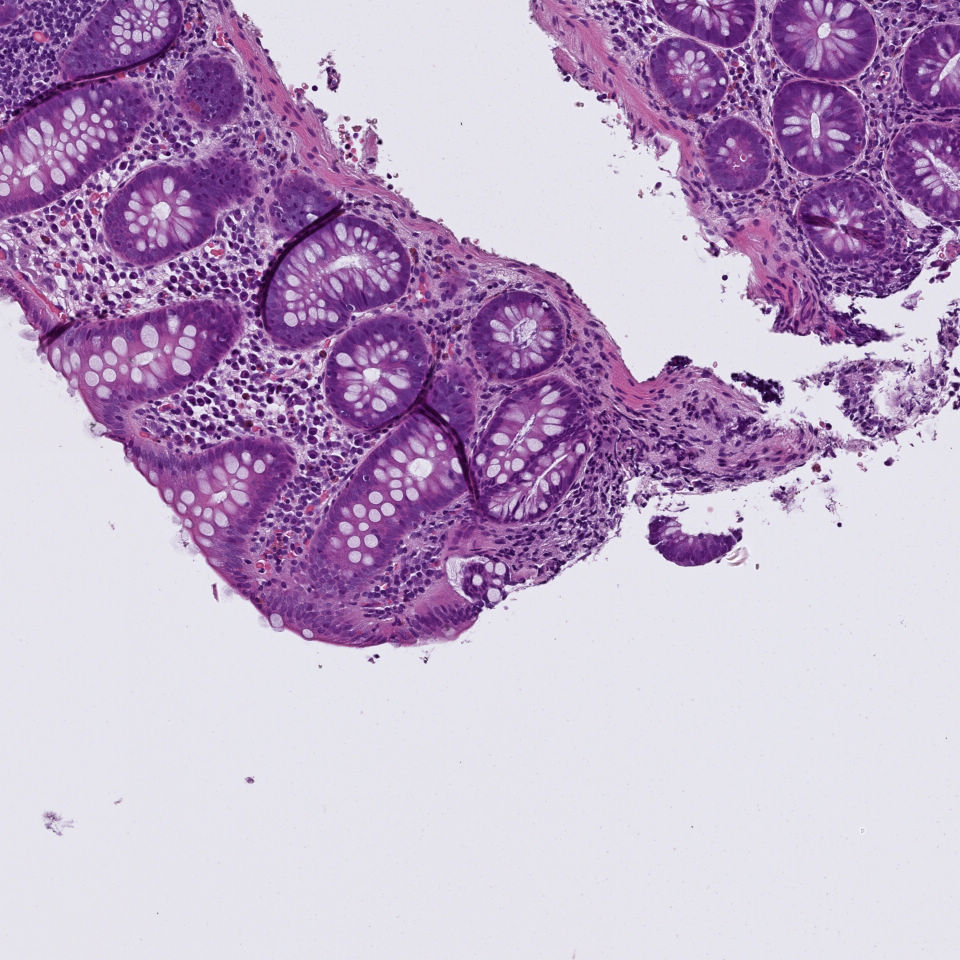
Colon biopsy, H&E, 10×.
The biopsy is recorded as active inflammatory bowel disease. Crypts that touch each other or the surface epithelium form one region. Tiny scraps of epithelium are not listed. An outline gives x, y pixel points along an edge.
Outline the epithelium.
178,0 110,0 62,59 79,86 0,130 0,221 79,188 134,141 149,105 104,77 168,53 184,24
204,57 182,66 178,72 176,95 179,105 188,116 211,130 236,118 241,112 245,94 235,69 226,60
665,40 649,64 658,93 670,106 684,114 697,116 707,113 727,92 729,77 726,69 711,50 690,39
653,0 668,25 722,47 743,42 757,17 755,0
731,118 708,135 702,148 702,158 719,187 744,193 758,187 766,179 770,157 760,132 747,121
777,4 771,20 772,40 780,57 794,70 842,81 859,74 872,58 876,26 857,0 782,0
791,82 777,95 773,107 774,131 789,162 812,176 827,175 850,164 862,150 866,136 857,100 839,86 809,80
910,127 891,148 888,174 893,186 914,206 959,221 959,130 933,124
934,26 907,50 903,80 918,102 934,108 959,105 959,26
230,141 183,166 146,169 121,189 103,218 111,248 127,261 152,266 204,243 218,213 250,199 258,186 251,166 233,158
293,174 275,188 269,207 286,242 264,277 261,314 273,340 300,351 355,313 393,303 406,291 412,266 392,232 343,214 330,192
808,193 798,217 811,242 836,263 868,262 885,248 887,230 880,198 872,187 843,180
0,264 0,299 18,304 37,354 81,395 103,435 122,446 126,460 158,491 211,569 273,627 312,642 363,649 456,639 528,578 515,562 482,548 476,522 453,532 441,551 440,578 421,599 372,614 360,610 359,599 424,518 471,492 488,523 533,523 559,504 592,449 590,418 579,394 550,376 509,396 471,453 476,425 471,371 451,365 425,391 430,357 416,324 400,315 367,319 329,356 329,405 345,423 367,431 400,418 414,399 419,405 364,461 310,547 274,576 262,576 251,558 250,537 295,469 287,447 275,439 239,438 186,455 145,439 133,425 136,407 177,392 220,362 243,331 241,313 210,299 113,321 61,321
536,293 505,291 473,320 468,348 487,378 505,383 531,378 550,369 563,354 566,330 561,316
645,536 648,544 665,559 683,567 697,567 724,557 741,541 743,530 691,534 682,529 677,515 654,514 647,523
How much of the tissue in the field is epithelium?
About 45%.